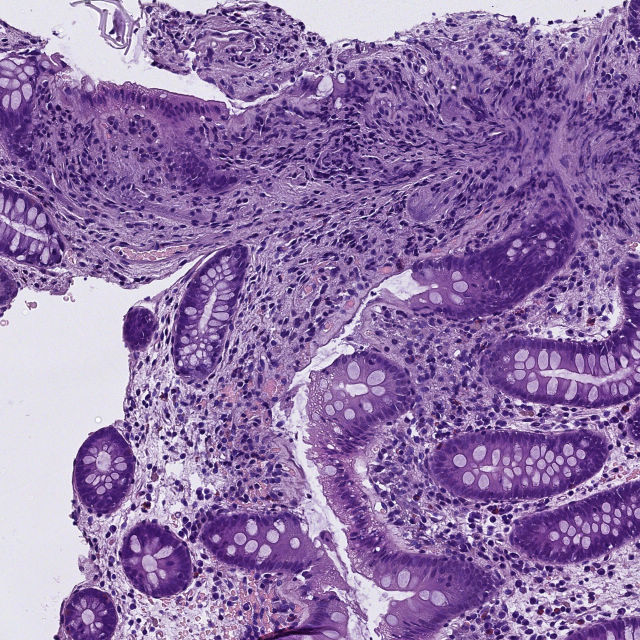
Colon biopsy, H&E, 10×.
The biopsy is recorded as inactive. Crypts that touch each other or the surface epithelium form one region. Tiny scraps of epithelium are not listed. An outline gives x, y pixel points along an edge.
Epithelium:
0,60 3,140 8,153 28,171 38,172 43,162 41,148 31,133 35,105 42,95 53,95 88,118 114,110 135,110 154,119 171,135 167,157 171,175 196,193 216,194 238,184 238,173 214,165 204,154 199,141 200,128 204,124 229,119 230,113 224,102 130,81 119,84 109,81 96,83 89,78 74,81 66,76 64,59 58,53 26,50
372,95 369,86 349,69 331,74 329,89 323,88 324,79 320,76 303,77 289,90 292,96 313,96 323,105 366,105
0,184 0,254 42,269 58,265 66,246 51,215 30,195
242,246 220,250 194,274 178,308 172,356 185,379 206,378 220,361 251,260
571,209 565,203 545,209 484,250 414,263 408,270 419,290 398,299 398,306 417,315 461,321 520,303 573,254 579,233
0,265 0,306 10,302 16,296 17,286 12,275
143,307 133,308 125,317 123,339 127,347 134,352 142,351 148,346 157,328 155,316
347,353 310,383 326,387 317,394 318,412 308,416 308,457 342,525 354,570 385,591 405,594 383,617 385,639 438,639 449,621 497,595 499,584 473,562 406,551 377,517 358,461 380,430 410,409 415,391 402,367 382,354
639,261 628,260 618,269 624,319 610,337 592,342 512,337 483,357 482,374 509,396 548,406 600,410 639,395
112,427 93,433 74,462 73,482 80,500 98,514 115,512 129,495 135,480 135,456
205,527 201,540 220,562 250,573 295,577 307,610 303,623 261,639 354,639 348,606 332,590 341,576 329,554 335,544 326,534 313,537 302,519 286,510 218,515
610,445 601,433 586,428 563,433 483,430 441,445 431,458 431,472 451,492 473,500 547,498 595,476 609,456
639,480 530,514 516,524 510,540 527,556 555,565 609,554 639,537
75,592 67,602 62,616 67,634 72,639 111,639 118,617 108,594 95,588
143,521 124,537 120,551 124,573 130,583 147,596 157,599 173,596 184,590 191,580 193,567 189,553 171,532 153,521
639,616 605,620 582,628 565,639 639,639
Epithelium makes up about 30% of the tissue, in 16 regions, 9 cut by the border.